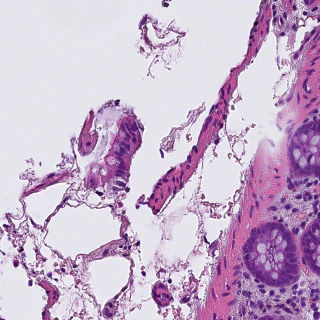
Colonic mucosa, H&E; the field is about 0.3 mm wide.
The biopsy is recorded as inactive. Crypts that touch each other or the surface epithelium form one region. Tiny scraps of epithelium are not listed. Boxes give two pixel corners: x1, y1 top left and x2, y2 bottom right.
Epithelium:
x1=85 y1=115 x2=145 y2=193
x1=284 y1=119 x2=319 y2=178
x1=241 y1=217 x2=319 y2=288
Epithelium makes up about 15% of the tissue, in 3 regions, 2 cut by the border.